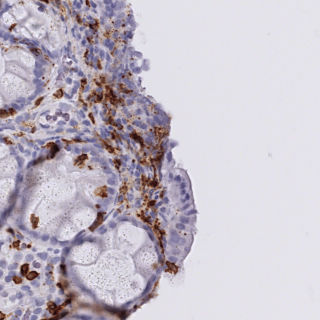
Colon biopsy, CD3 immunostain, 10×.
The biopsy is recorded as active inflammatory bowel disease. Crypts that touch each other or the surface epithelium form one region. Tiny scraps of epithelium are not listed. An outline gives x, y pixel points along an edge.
Epithelium:
35,0 0,0 0,120 17,116 46,93 70,43 67,22
0,133 0,230 12,223 29,240 59,248 62,282 81,306 45,319 122,319 154,298 162,277 182,270 199,213 183,165 172,159 162,172 174,210 164,234 131,214 109,218 120,175 99,149 55,141 27,160
Epithelium makes up about 50% of the tissue, in 2 regions, 2 cut by the border.